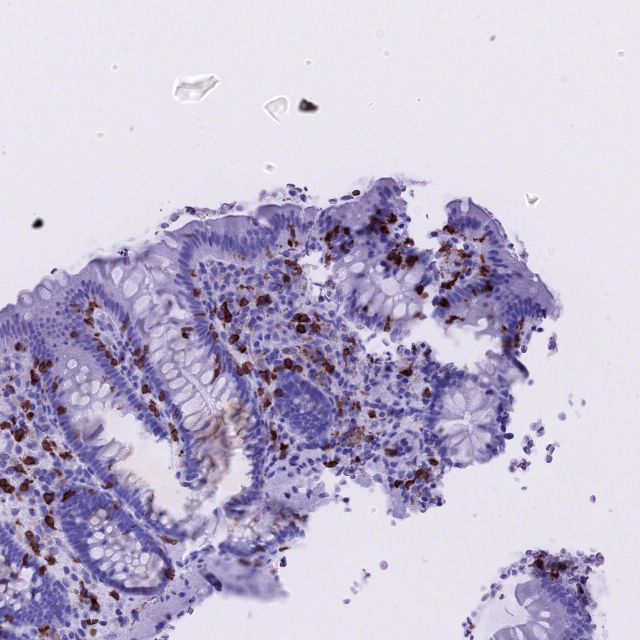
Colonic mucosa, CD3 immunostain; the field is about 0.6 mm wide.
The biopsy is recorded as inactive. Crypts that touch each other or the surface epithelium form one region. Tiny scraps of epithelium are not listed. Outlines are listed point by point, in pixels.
Epithelium:
(437, 271) (395, 240) (409, 184) (384, 178) (339, 207) (266, 205) (193, 221) (133, 255) (46, 278) (0, 311) (0, 357) (28, 358) (66, 441) (155, 531) (196, 541) (223, 529) (221, 549) (250, 558) (291, 538) (296, 515) (264, 490) (264, 422) (208, 319) (197, 264) (256, 262) (317, 239) (346, 317) (393, 341) (423, 319); excluding (241, 449) (242, 456) (249, 467) (246, 472) (249, 483) (243, 486) (210, 516) (200, 514) (199, 509) (202, 507) (204, 500) (213, 493) (218, 480) (230, 470) (232, 460) (236, 455) (235, 450); excluding (97, 313) (107, 313) (117, 322) (133, 348) (141, 370) (178, 427) (182, 483) (193, 494) (184, 506) (182, 517) (176, 517) (158, 505) (156, 492) (132, 470) (119, 466) (132, 456) (131, 447) (115, 438) (105, 437) (106, 420) (97, 413) (98, 408) (116, 411) (123, 418) (131, 414) (141, 425) (142, 433) (154, 437) (158, 442) (169, 441) (171, 438) (170, 430) (139, 396) (98, 337) (93, 326)
(457, 199) (447, 207) (446, 228) (480, 246) (481, 269) (470, 282) (435, 298) (432, 318) (445, 329) (470, 327) (475, 337) (495, 340) (498, 350) (490, 349) (474, 370) (451, 368) (427, 396) (424, 426) (439, 455) (466, 468) (486, 464) (504, 451) (512, 388) (526, 377) (517, 357) (520, 334) (553, 317) (559, 305) (516, 255) (492, 214) (469, 199)
(276, 378) (274, 397) (283, 418) (300, 436) (324, 436) (332, 426) (334, 406) (318, 388) (287, 371)
(62, 495) (56, 507) (60, 526) (95, 577) (128, 595) (151, 596) (165, 589) (173, 575) (172, 562) (129, 513) (94, 489) (75, 487)
(0, 521) (0, 619) (56, 631) (75, 613) (65, 589)
(490, 639) (594, 639) (589, 599) (562, 577) (536, 571) (515, 587) (523, 618)
Epithelium makes up about 50% of the tissue, in 6 regions, 3 cut by the border.